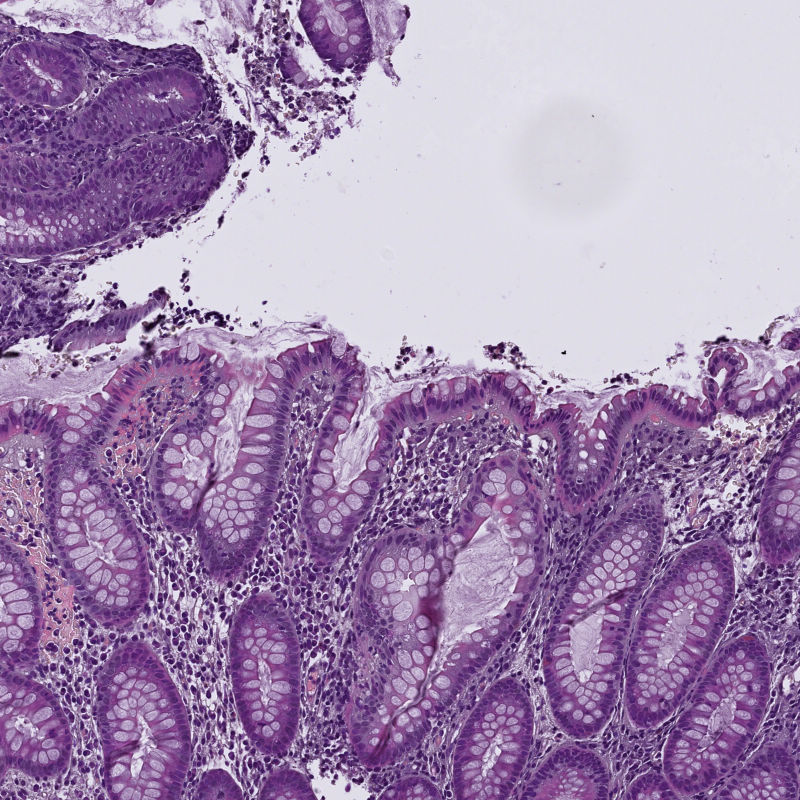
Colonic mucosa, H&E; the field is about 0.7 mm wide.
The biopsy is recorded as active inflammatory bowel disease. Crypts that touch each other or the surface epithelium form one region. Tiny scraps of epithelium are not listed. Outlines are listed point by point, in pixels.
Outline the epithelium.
5,57 0,80 21,101 59,107 72,103 84,88 83,63 64,46 26,41
202,85 180,68 129,75 106,88 78,117 74,130 84,139 108,145 174,127 200,110
284,42 280,47 280,51 275,55 276,67 282,75 281,81 302,91 319,87 320,82 318,79 310,77 299,63 294,51
301,0 298,18 318,56 337,72 364,71 373,58 374,36 362,0 327,0 346,30 343,35 321,14 321,3
231,156 218,140 193,144 158,137 57,196 42,192 66,185 70,177 64,164 44,157 0,157 0,254 62,255 106,240 130,223 203,203 220,187
799,327 778,344 791,363 766,381 749,376 742,355 718,351 698,393 654,384 601,403 595,415 572,402 549,406 513,371 415,385 384,405 364,467 345,486 336,458 360,428 369,381 356,350 334,336 252,361 239,354 224,360 200,344 159,352 144,342 143,351 76,410 37,396 1,404 0,448 27,438 43,454 41,510 68,584 95,618 117,626 142,612 152,577 140,531 101,469 101,456 125,411 153,380 182,380 195,397 151,459 155,501 168,525 195,539 209,575 221,582 239,576 268,532 294,396 311,375 331,376 334,395 305,475 301,521 315,560 332,566 374,505 408,428 495,407 524,432 556,442 557,498 574,510 611,484 623,443 639,422 698,429 722,416 749,421 779,409 799,392
168,296 161,288 152,293 143,304 110,312 99,318 74,321 57,336 54,347 57,351 71,353 99,345 121,343 126,340 128,333 134,327 143,323 161,308
519,456 481,467 447,529 391,533 364,559 354,591 360,678 348,725 368,766 391,764 427,737 506,645 537,592 547,553 544,504; excluding 493,520 505,531 516,560 516,581 510,586 512,592 507,604 498,613 482,620 475,630 467,633 442,658 439,650 448,614 446,589 456,569 458,557 472,547 473,539 481,527
647,492 614,516 576,564 554,603 542,670 552,714 578,738 599,732 609,720 624,668 625,706 638,726 669,717 694,686 664,750 665,774 642,776 622,798 680,799 678,792 710,787 744,752 767,709 773,660 752,634 710,657 736,592 732,557 714,540 680,555 627,640 667,524 659,496
799,419 773,455 761,493 758,542 774,564 799,553
0,536 0,779 9,772 51,778 67,766 74,739 56,695 16,671 39,657 44,609 34,565
262,594 251,597 236,615 228,669 246,734 261,752 279,755 299,729 302,658 288,613
129,643 97,683 103,782 110,799 181,799 192,757 187,712 156,654
512,678 496,683 483,696 455,741 456,799 507,799 522,774 534,739 535,714 527,694
612,777 597,754 581,747 561,746 541,765 518,799 610,799
793,757 781,745 763,748 712,799 798,799
193,798 244,799 240,788 231,776 222,770 211,771 204,778
318,799 310,782 291,768 281,769 271,775 258,796 258,799
442,799 439,791 431,782 418,776 409,777 392,785 379,799
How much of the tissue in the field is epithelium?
About 55%.